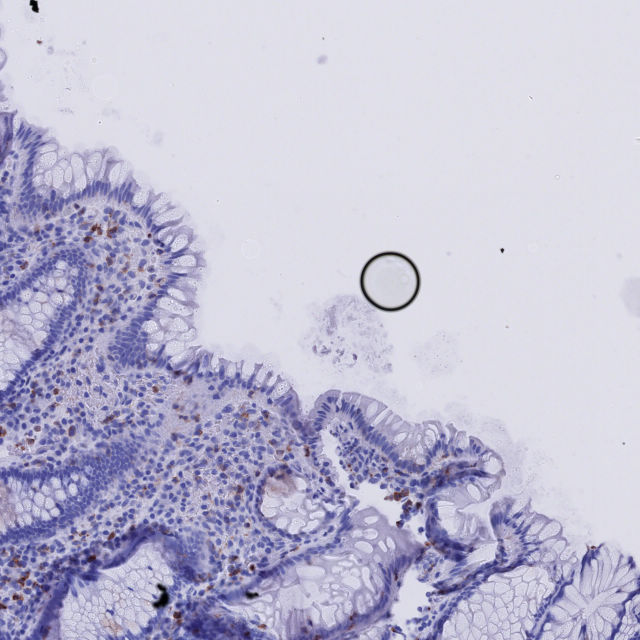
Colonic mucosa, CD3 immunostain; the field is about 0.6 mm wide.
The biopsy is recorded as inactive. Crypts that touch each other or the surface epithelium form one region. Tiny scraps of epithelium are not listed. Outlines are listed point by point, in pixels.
Epithelium:
0,23 0,171 14,152 21,158 10,219 28,226 79,206 113,205 145,227 161,277 108,341 110,367 165,373 215,401 244,396 270,408 299,436 326,489 296,463 272,466 255,490 258,522 301,542 339,521 324,542 200,601 172,639 394,639 389,611 415,570 430,583 438,557 456,595 421,639 639,639 635,557 607,544 580,553 564,525 514,494 494,500 507,468 479,437 436,417 410,422 354,390 330,388 308,407 275,368 257,362 247,372 245,361 194,345 206,265 194,229 172,216 176,204 121,171 125,163 112,150 65,154 48,129 3,106; excluding 336,421 350,426 396,469 410,475 421,475 444,459 480,459 485,464 483,468 443,473 428,492 424,533 436,555 417,539 412,530 401,523 393,523 374,505 362,507 360,501 349,493 341,481 338,467 326,452 326,435
81,249 57,251 0,293 0,405 55,348 85,298 93,262
137,446 113,442 44,469 1,467 0,547 50,537 84,517 132,475
203,535 165,526 132,531 116,556 65,575 26,639 144,639 178,593 201,578
Epithelium makes up about 60% of the tissue, in 4 regions, 4 cut by the border.